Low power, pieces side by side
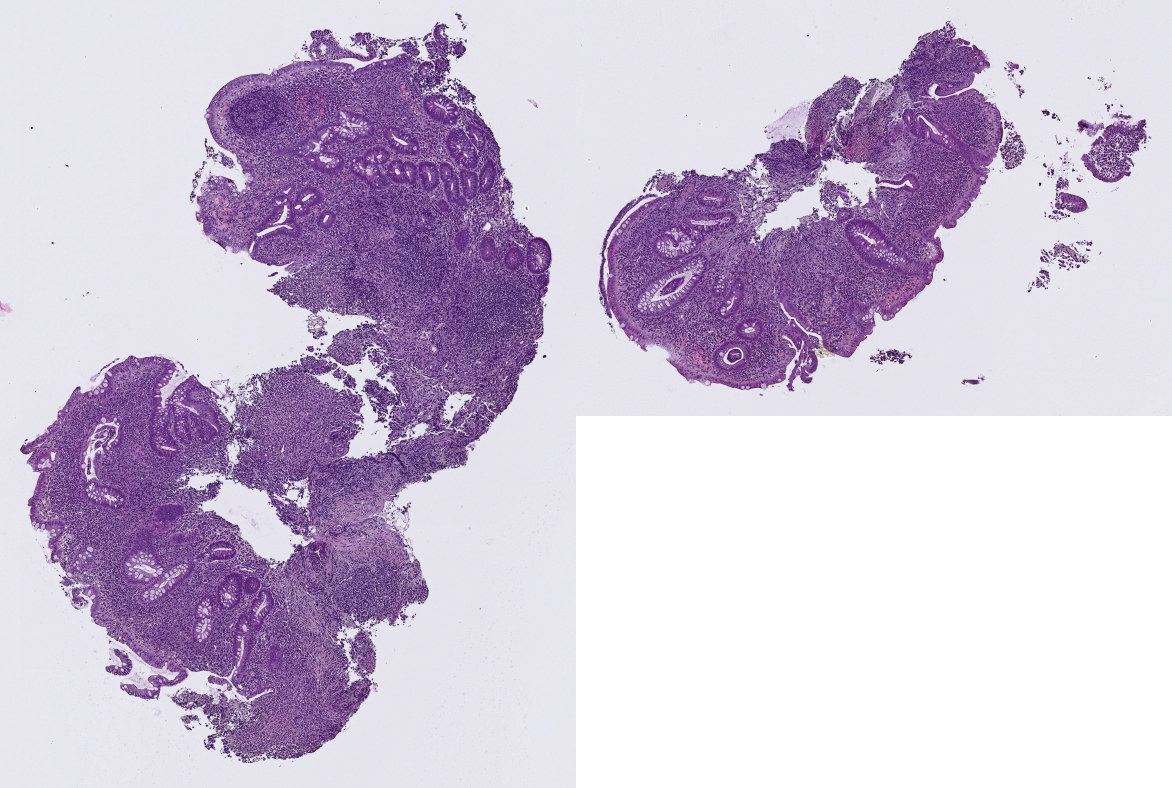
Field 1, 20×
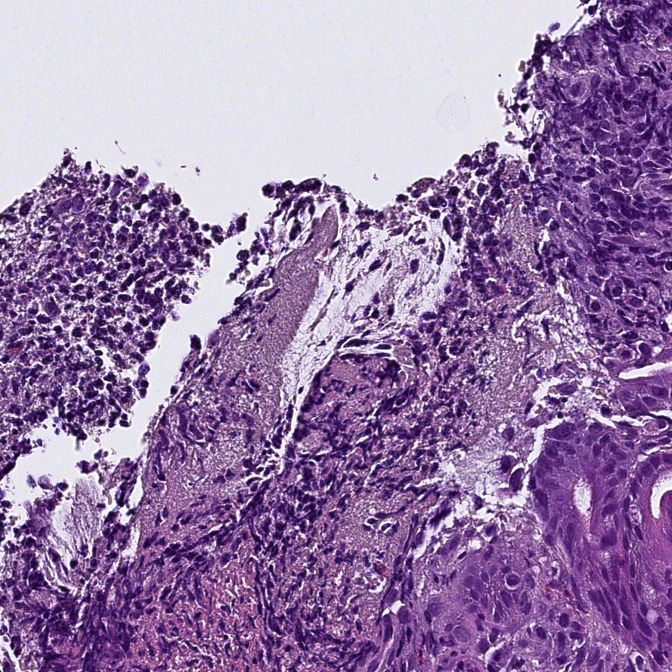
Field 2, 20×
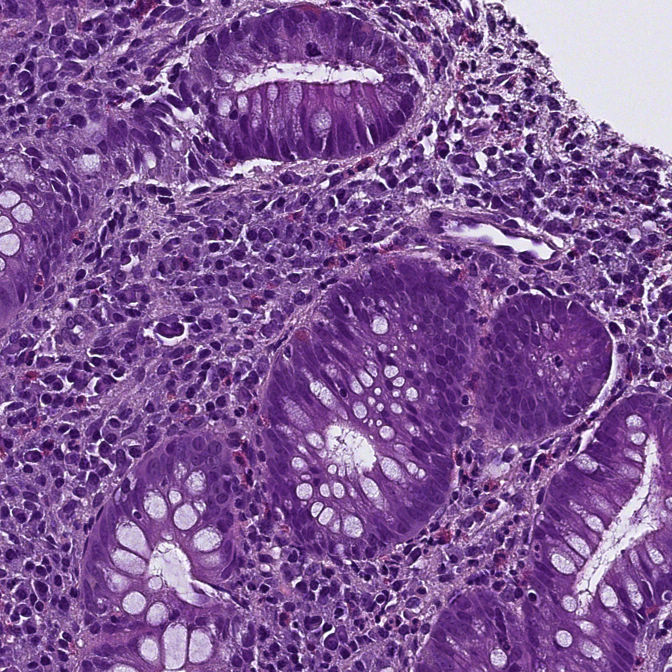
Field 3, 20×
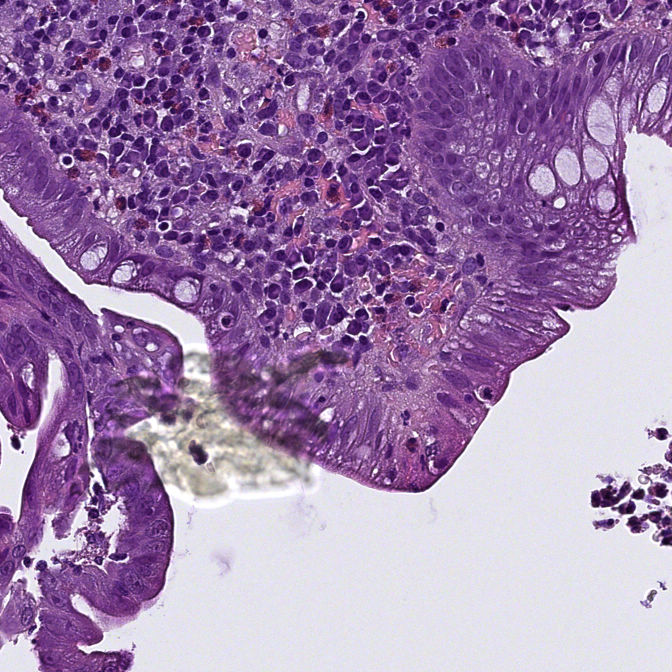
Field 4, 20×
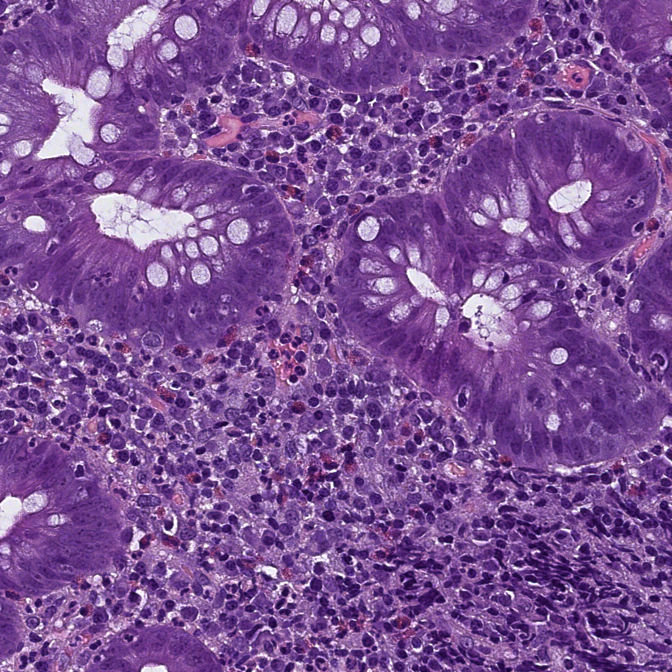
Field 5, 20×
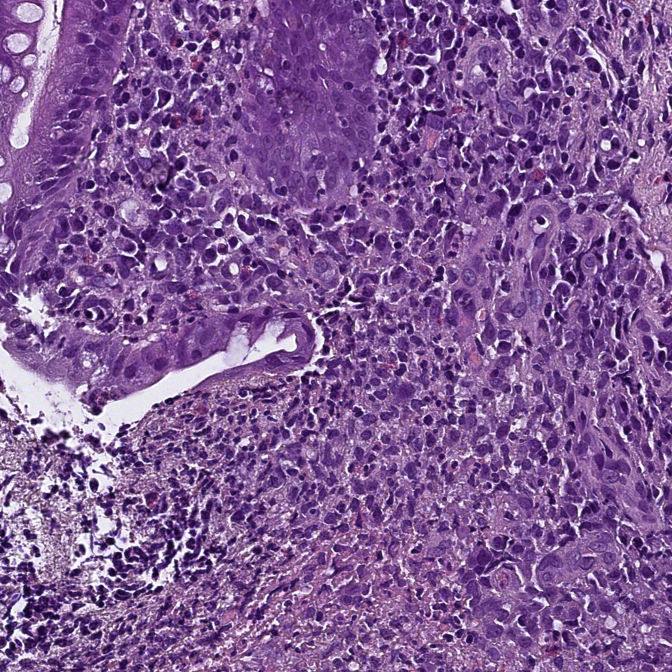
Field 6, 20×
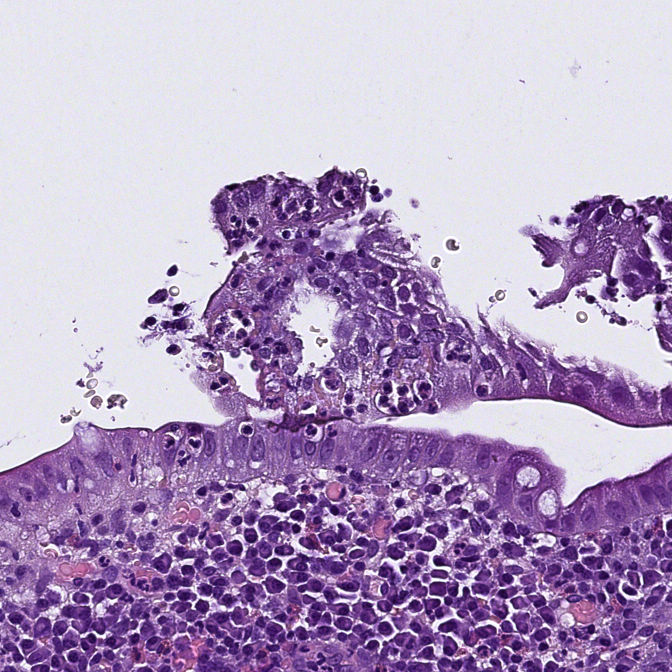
Endoscopic colon biopsy, H&E.
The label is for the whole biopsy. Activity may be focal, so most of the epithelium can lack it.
Inflammatory bowel disease, active.